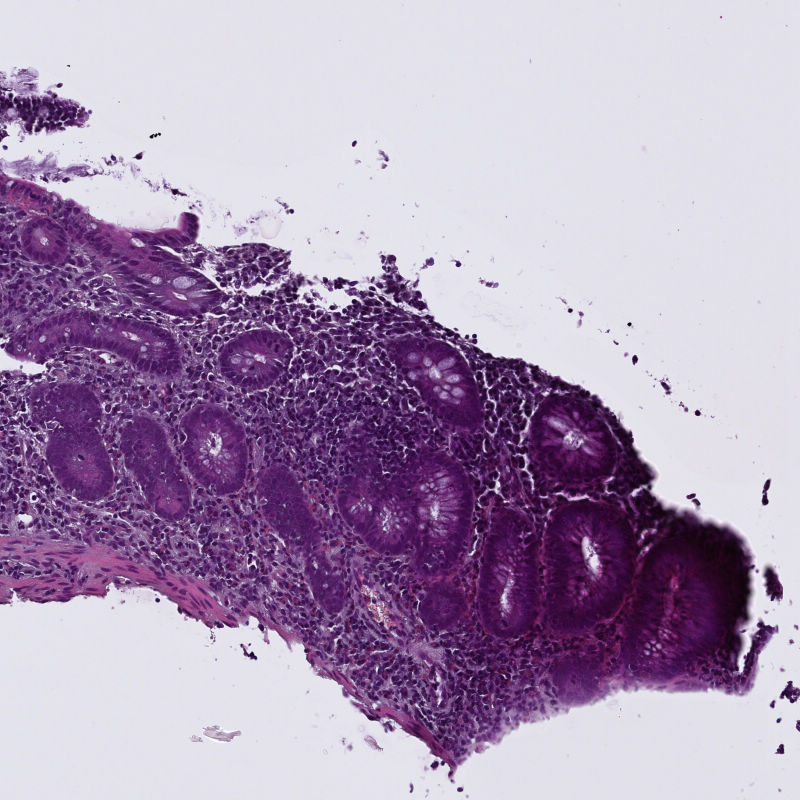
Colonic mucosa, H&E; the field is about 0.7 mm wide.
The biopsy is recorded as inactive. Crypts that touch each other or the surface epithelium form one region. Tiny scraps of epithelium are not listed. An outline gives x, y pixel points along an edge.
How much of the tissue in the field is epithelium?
About 35%.
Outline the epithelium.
0,174 1,201 43,213 21,231 22,248 33,260 53,265 71,248 98,257 133,301 179,318 201,316 220,303 218,287 180,257 198,236 196,215 185,212 174,227 157,231 124,229 95,218 71,199
6,346 10,356 29,363 43,362 61,348 104,350 148,377 164,382 178,377 183,366 183,354 175,337 156,324 83,308 50,316 24,328
37,386 29,397 33,416 49,428 46,456 53,473 66,491 81,500 94,501 106,496 115,476 100,436 101,407 97,397 77,383
284,334 260,329 240,335 221,352 220,371 232,384 251,391 272,384 288,366 294,350
397,341 390,355 398,371 433,413 460,430 478,428 484,418 472,372 462,356 448,344 431,338
138,417 121,435 125,464 156,514 170,522 178,521 191,505 188,483 162,427 149,417
202,405 182,424 186,466 200,484 222,496 236,492 244,485 249,471 250,446 246,432 225,410
269,469 260,478 257,487 263,514 270,526 301,557 317,601 327,611 338,612 347,601 347,588 323,546 302,486 284,468 276,466
350,465 340,475 338,508 368,546 383,555 411,553 433,575 448,573 462,560 471,541 474,494 469,477 452,458 428,446 390,480 374,459
512,509 494,519 477,593 484,626 504,640 525,633 542,607 539,542 525,516
547,399 535,413 530,427 530,450 536,467 556,479 578,485 606,477 612,470 616,445 596,411 573,394
602,503 580,501 561,508 546,533 550,590 545,620 566,635 583,633 611,616 623,602 637,564 632,528
454,580 434,583 427,590 420,606 423,620 434,630 443,631 453,627 466,610 467,598
687,559 664,551 650,562 619,647 571,655 555,664 552,681 560,702 579,706 613,689 667,683 697,670 721,618 711,591